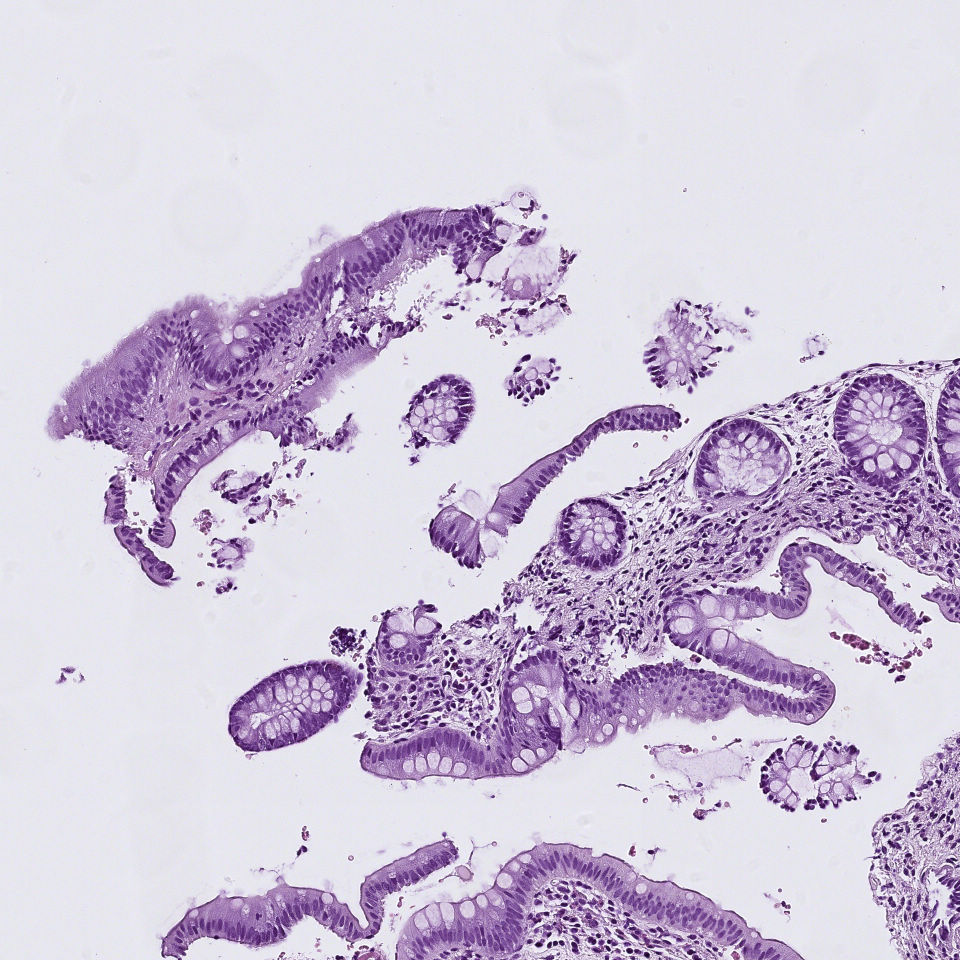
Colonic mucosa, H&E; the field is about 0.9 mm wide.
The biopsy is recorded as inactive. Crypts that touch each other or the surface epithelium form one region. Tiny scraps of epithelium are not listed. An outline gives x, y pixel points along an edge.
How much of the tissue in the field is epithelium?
About 50%.
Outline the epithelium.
(512, 230) (490, 207) (398, 213) (326, 250) (302, 272) (299, 286) (250, 301) (233, 315) (199, 298) (165, 309) (128, 337) (108, 362) (64, 391) (66, 404) (56, 404) (47, 420) (49, 434) (63, 439) (80, 431) (85, 438) (115, 445) (136, 408) (166, 373) (213, 386) (250, 376) (323, 321) (337, 291) (347, 302) (362, 298) (426, 262) (437, 250) (451, 258) (454, 273) (465, 276) (465, 286) (479, 284) (487, 264) (509, 243)
(418, 319) (409, 313) (406, 322) (394, 321) (383, 312) (374, 318) (372, 325) (363, 324) (359, 331) (350, 334) (339, 332) (318, 357) (296, 393) (267, 406) (228, 416) (225, 419) (225, 431) (211, 427) (195, 444) (181, 452) (157, 481) (152, 500) (157, 517) (150, 533) (152, 541) (161, 548) (171, 547) (175, 536) (171, 515) (186, 487) (202, 469) (247, 436) (268, 432) (280, 440) (279, 446) (283, 449) (293, 443) (301, 445) (304, 451) (318, 452) (323, 448) (335, 452) (347, 450) (353, 439) (348, 420) (345, 419) (331, 436) (327, 436) (318, 429) (318, 424) (309, 414) (353, 369) (379, 355) (391, 340) (402, 338) (420, 324)
(466, 380) (451, 374) (443, 375) (425, 386) (414, 398) (410, 409) (401, 418) (410, 429) (405, 448) (411, 447) (419, 452) (422, 447) (429, 448) (432, 444) (445, 447) (464, 432) (476, 402)
(555, 358) (533, 360) (530, 354) (525, 354) (520, 359) (524, 363) (528, 362) (529, 366) (524, 369) (518, 364) (513, 369) (512, 374) (504, 382) (507, 394) (522, 400) (525, 405) (532, 402) (536, 396) (543, 395) (550, 389) (549, 382) (553, 378) (553, 373) (560, 370)
(680, 298) (664, 312) (667, 332) (646, 344) (642, 363) (658, 389) (685, 386) (690, 395) (698, 386) (698, 378) (714, 372) (718, 362) (711, 362) (711, 357) (726, 349) (711, 342) (723, 329) (729, 331) (732, 323) (715, 317) (711, 303) (703, 305)
(873, 374) (842, 395) (833, 434) (853, 473) (873, 488) (888, 490) (920, 465) (929, 426) (926, 406) (912, 386) (891, 374)
(959, 372) (947, 384) (940, 396) (936, 410) (937, 451) (948, 486) (958, 499)
(116, 475) (111, 479) (110, 487) (105, 495) (105, 517) (114, 526) (115, 535) (120, 544) (139, 559) (140, 566) (148, 578) (158, 586) (165, 587) (175, 579) (174, 570) (146, 545) (140, 536) (140, 531) (128, 524) (126, 486) (120, 476)
(681, 415) (664, 405) (635, 405) (613, 411) (590, 425) (566, 446) (534, 463) (499, 492) (482, 523) (454, 506) (445, 507) (429, 525) (432, 544) (450, 554) (459, 564) (474, 568) (482, 560) (484, 552) (480, 535) (492, 531) (506, 536) (509, 527) (524, 520) (541, 491) (562, 473) (569, 462) (581, 456) (602, 433) (636, 430) (666, 432) (681, 425)
(582, 498) (564, 511) (559, 523) (559, 544) (579, 569) (604, 572) (619, 564) (626, 552) (627, 523) (618, 508) (606, 500)
(789, 449) (774, 431) (761, 422) (736, 419) (717, 430) (704, 444) (695, 465) (693, 486) (702, 497) (720, 498) (724, 483) (720, 461) (726, 457) (741, 464) (755, 463) (761, 471) (768, 472) (769, 476) (763, 482) (772, 492) (791, 468)
(929, 619) (925, 615) (917, 618) (910, 606) (897, 603) (892, 592) (873, 574) (831, 548) (814, 542) (795, 543) (778, 563) (777, 592) (744, 586) (727, 587) (717, 593) (709, 589) (693, 591) (671, 601) (663, 610) (664, 632) (677, 647) (699, 653) (755, 681) (788, 686) (792, 692) (799, 691) (800, 696) (729, 680) (677, 661) (643, 664) (599, 685) (583, 685) (571, 677) (558, 650) (545, 649) (507, 671) (501, 694) (500, 731) (492, 744) (480, 744) (451, 728) (435, 728) (398, 744) (368, 744) (360, 755) (360, 766) (377, 778) (400, 782) (433, 776) (460, 780) (520, 778) (539, 769) (565, 746) (574, 742) (606, 745) (620, 727) (635, 730) (648, 723) (655, 712) (702, 723) (718, 721) (743, 707) (757, 717) (814, 724) (827, 713) (836, 696) (835, 686) (826, 674) (776, 656) (728, 628) (709, 625) (710, 620) (741, 622) (768, 613) (782, 620) (802, 614) (812, 594) (804, 573) (811, 567) (808, 558) (816, 560) (827, 574) (872, 594) (896, 624) (917, 632)
(429, 604) (420, 604) (413, 611) (410, 630) (395, 626) (396, 612) (388, 612) (383, 617) (378, 633) (381, 661) (389, 668) (406, 672) (427, 658) (441, 630) (440, 623) (431, 615) (434, 609)
(937, 586) (927, 596) (928, 600) (939, 607) (946, 619) (959, 624) (959, 586)
(362, 676) (333, 660) (284, 668) (235, 703) (229, 713) (229, 733) (237, 745) (253, 753) (302, 742) (345, 710) (361, 688)
(759, 786) (769, 801) (779, 804) (787, 812) (794, 812) (800, 796) (789, 784) (790, 774) (794, 769) (809, 768) (812, 781) (819, 781) (817, 795) (806, 800) (804, 810) (812, 811) (816, 806) (824, 810) (829, 805) (838, 809) (843, 801) (857, 800) (854, 785) (864, 788) (878, 782) (882, 775) (876, 770) (863, 774) (858, 766) (852, 775) (838, 774) (834, 779) (823, 781) (822, 778) (826, 774) (857, 761) (860, 750) (855, 744) (843, 744) (835, 737) (826, 742) (820, 750) (816, 744) (798, 735) (785, 751) (779, 747) (764, 761) (760, 768)
(458, 850) (452, 842) (444, 840) (427, 845) (369, 875) (360, 888) (358, 902) (366, 926) (360, 923) (347, 904) (332, 894) (283, 883) (264, 896) (217, 896) (191, 909) (163, 942) (165, 953) (174, 958) (183, 955) (192, 943) (201, 938) (228, 940) (253, 948) (268, 947) (283, 941) (295, 925) (308, 917) (347, 941) (368, 940) (381, 929) (387, 896) (415, 885) (448, 866) (457, 857)
(396, 945) (396, 959) (435, 959) (447, 948) (473, 949) (492, 957) (510, 954) (523, 942) (526, 914) (536, 892) (553, 880) (576, 878) (640, 919) (705, 934) (724, 947) (732, 947) (737, 958) (802, 959) (786, 943) (763, 937) (739, 915) (700, 893) (647, 878) (614, 856) (596, 856) (571, 843) (544, 843) (521, 851) (500, 870) (488, 890) (454, 902) (450, 919) (441, 913) (434, 922) (428, 908) (421, 908) (408, 920)
(947, 873) (941, 883) (950, 892) (947, 912) (950, 923) (956, 925) (959, 923) (959, 877)